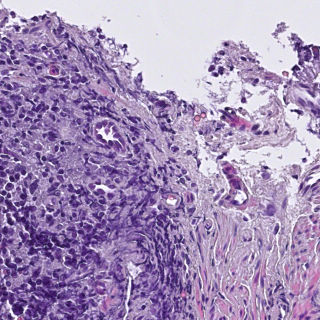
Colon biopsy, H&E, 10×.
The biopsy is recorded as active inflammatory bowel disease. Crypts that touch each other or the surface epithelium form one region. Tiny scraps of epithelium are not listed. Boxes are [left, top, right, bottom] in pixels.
Epithelium makes up under 5% of the tissue, in 1 region, 1 cut by the border.
Epithelium:
[291, 45, 319, 82]